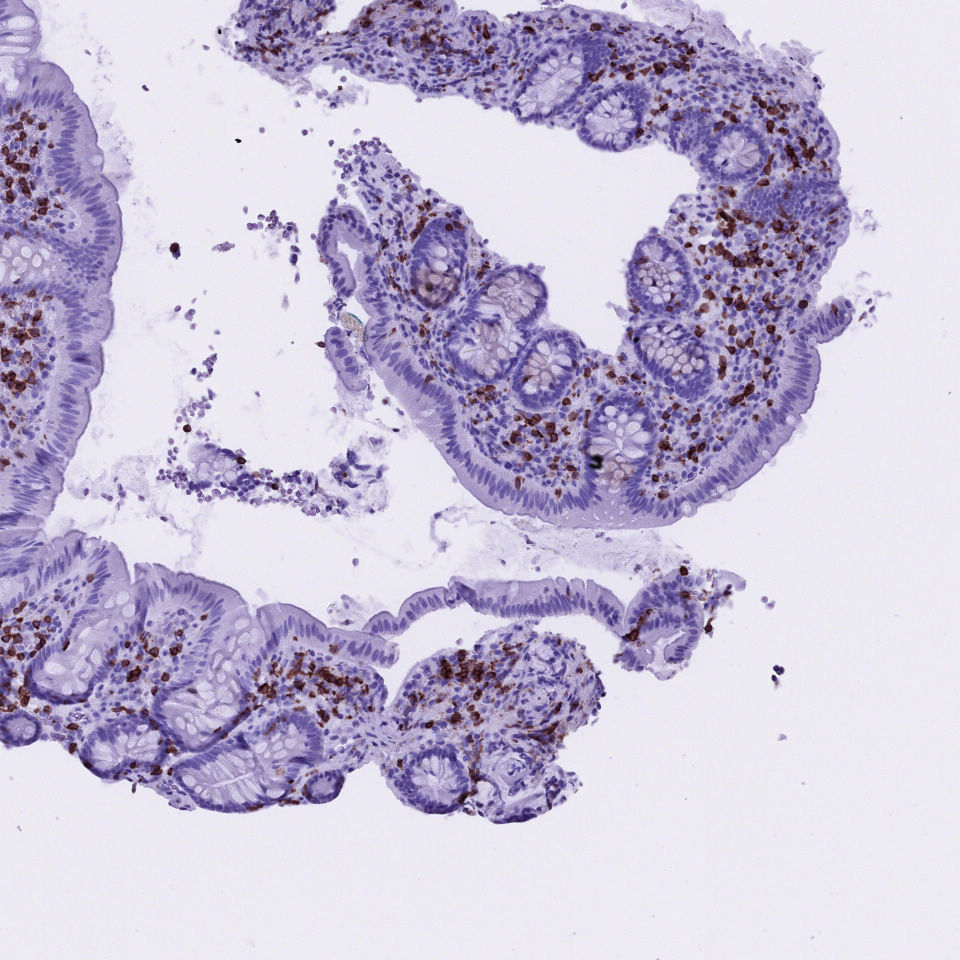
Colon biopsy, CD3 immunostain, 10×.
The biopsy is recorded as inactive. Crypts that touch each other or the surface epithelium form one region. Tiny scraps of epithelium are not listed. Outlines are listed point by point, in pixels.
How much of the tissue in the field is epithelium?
About 45%.
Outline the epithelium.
0,0 0,123 29,110 46,117 46,175 79,220 69,235 28,223 0,224 0,299 45,302 53,311 59,342 42,435 0,467 0,628 81,570 85,582 83,600 56,641 29,662 0,656 0,699 12,674 22,671 24,685 36,698 54,705 81,703 115,670 120,653 143,631 151,612 185,607 201,626 177,678 156,693 149,713 130,710 93,730 80,760 95,776 116,781 159,770 175,749 189,752 172,769 177,785 201,808 248,813 284,801 303,771 322,756 321,730 309,715 296,711 229,737 249,715 264,666 283,643 388,669 399,659 393,637 428,613 467,604 502,619 588,616 617,638 611,661 626,671 640,673 653,659 656,641 678,632 663,648 665,661 679,663 692,654 704,622 697,590 706,579 691,567 679,566 653,579 627,604 592,578 471,581 454,576 445,586 413,593 396,615 384,610 359,628 328,626 290,603 265,604 251,613 232,587 162,564 137,563 132,574 114,543 78,529 49,536 46,520 90,421 91,393 105,370 103,344 115,324 111,290 124,243 123,215 88,107 67,73 39,52 38,16 24,0
614,40 592,33 557,39 526,70 510,106 516,119 542,124 563,114 610,62
644,86 619,83 599,93 577,118 580,140 604,152 622,153 631,149 642,135 651,106 651,95
673,115 668,127 672,146 717,183 736,185 769,167 766,140 750,124 724,123 701,108
318,229 317,248 331,286 345,299 353,296 368,315 361,347 355,347 337,326 324,336 325,356 346,390 363,391 364,373 370,368 460,484 481,504 558,530 670,526 738,489 776,456 802,423 820,379 818,346 839,336 856,311 853,302 841,295 801,320 788,341 783,380 775,398 696,482 674,493 653,492 644,485 658,439 657,426 642,399 619,393 605,399 584,427 583,472 577,485 547,490 509,475 482,457 463,430 454,397 416,366 394,326 378,274 376,238 364,216 343,206 330,211
448,217 425,225 411,249 411,292 418,302 432,310 447,306 457,296 468,261 467,229 460,221
650,234 633,250 625,273 626,293 660,319 632,331 632,352 651,375 676,394 696,400 712,388 715,373 702,342 678,320 697,300 692,268 673,242
845,200 836,179 802,174 757,184 738,198 735,210 743,221 762,228 842,217
508,265 493,272 468,298 444,333 443,350 462,376 485,384 510,376 520,403 543,410 570,384 579,364 579,346 574,335 560,327 532,337 532,327 547,306 548,288 530,267
189,454 193,464 189,472 190,486 195,490 205,490 228,481 238,482 251,476 243,456 213,442 199,443
4,715 0,719 0,737 5,744 13,747 24,747 41,738 43,727 39,720 33,715 23,710
420,751 405,766 398,790 410,805 425,813 448,814 457,810 468,794 468,778 457,755 441,747
343,775 338,771 330,770 314,777 304,790 306,797 313,802 325,802 332,799 342,791 345,785